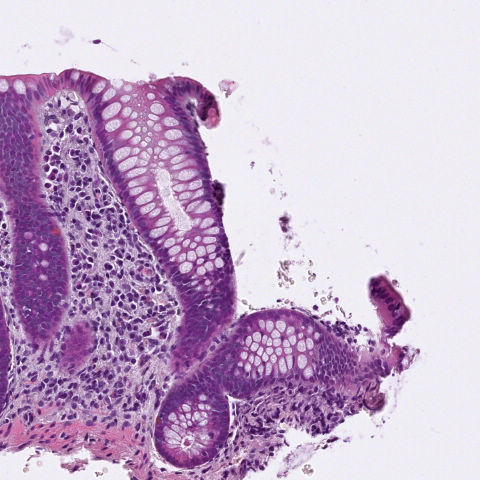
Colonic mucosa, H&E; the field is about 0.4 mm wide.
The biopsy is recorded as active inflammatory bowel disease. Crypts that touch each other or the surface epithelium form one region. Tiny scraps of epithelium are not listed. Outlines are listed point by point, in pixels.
Epithelium:
0,75 0,192 12,230 14,303 27,336 49,340 68,304 66,242 43,194 41,112 51,99 75,95 91,117 108,177 180,300 172,360 182,369 229,321 237,300 196,122 214,123 214,96 181,76 116,86 77,68; excluding 158,170 166,170 169,173 172,182 171,187 173,190 173,195 175,199 181,204 183,210 192,222 191,227 181,234 179,233 179,230 176,226 175,219 169,213 163,203 160,191 157,186
0,287 0,419 9,398 10,367 12,361 10,332 6,321 6,311 1,297
80,324 71,329 70,335 63,342 57,356 59,366 69,373 74,372 83,365 91,351 91,336 86,328
403,298 383,276 370,280 369,298 381,320 380,347 374,351 350,346 294,309 245,317 224,344 168,393 155,423 159,455 182,470 213,460 230,435 228,395 243,399 268,388 320,386 374,396 382,380 404,366 405,349 388,341 410,318
Epithelium makes up about 50% of the tissue, in 4 regions, 2 cut by the border.